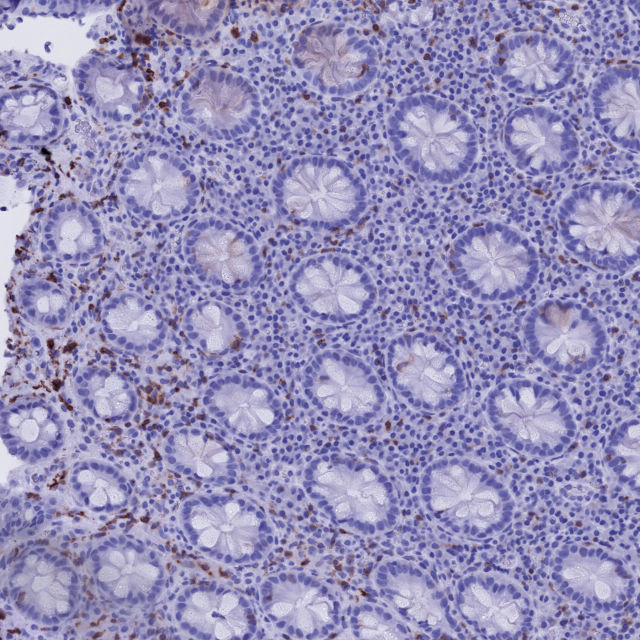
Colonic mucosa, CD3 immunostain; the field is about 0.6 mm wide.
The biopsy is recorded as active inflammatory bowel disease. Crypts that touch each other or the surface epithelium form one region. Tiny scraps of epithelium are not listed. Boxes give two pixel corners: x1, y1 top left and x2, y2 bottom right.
Epithelium:
x1=0 y1=85 x2=62 y2=145
x1=0 y1=0 x2=110 y2=13
x1=73 y1=54 x2=145 y2=122
x1=145 y1=0 x2=226 y2=37
x1=180 y1=67 x2=261 y2=141
x1=293 y1=24 x2=378 y2=96
x1=388 y1=95 x2=478 y2=184
x1=491 y1=34 x2=576 y2=96
x1=503 y1=107 x2=579 y2=174
x1=590 y1=65 x2=639 y2=151
x1=43 y1=200 x2=104 y2=263
x1=118 y1=150 x2=200 y2=222
x1=184 y1=218 x2=263 y2=292
x1=272 y1=156 x2=368 y2=232
x1=289 y1=255 x2=376 y2=323
x1=448 y1=222 x2=539 y2=301
x1=558 y1=182 x2=639 y2=271
x1=19 y1=280 x2=74 y2=330
x1=74 y1=364 x2=138 y2=422
x1=101 y1=293 x2=167 y2=354
x1=185 y1=300 x2=248 y2=358
x1=203 y1=373 x2=285 y2=441
x1=303 y1=351 x2=386 y2=426
x1=386 y1=332 x2=466 y2=411
x1=487 y1=380 x2=576 y2=457
x1=524 y1=300 x2=607 y2=374
x1=0 y1=479 x2=81 y2=627
x1=0 y1=397 x2=66 y2=464
x1=70 y1=460 x2=132 y2=513
x1=163 y1=428 x2=238 y2=486
x1=180 y1=494 x2=274 y2=565
x1=303 y1=454 x2=399 y2=534
x1=420 y1=458 x2=514 y2=539
x1=604 y1=419 x2=639 y2=496
x1=89 y1=534 x2=167 y2=608
x1=175 y1=580 x2=258 y2=639
x1=259 y1=571 x2=343 y2=639
x1=348 y1=560 x2=534 y2=639
x1=551 y1=544 x2=636 y2=613
Epithelium makes up about 40% of the tissue, in 39 regions, 11 cut by the border.